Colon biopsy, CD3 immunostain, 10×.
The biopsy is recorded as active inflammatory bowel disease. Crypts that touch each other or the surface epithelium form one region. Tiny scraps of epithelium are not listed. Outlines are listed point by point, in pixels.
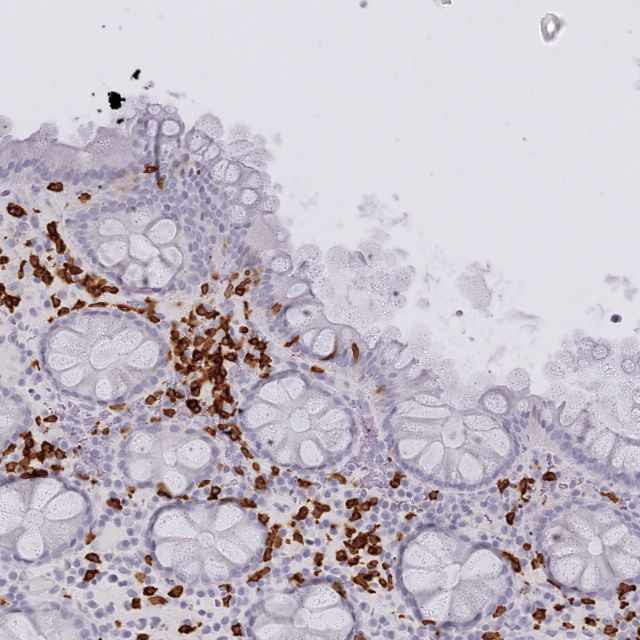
Epithelium:
0,116 0,189 113,188 67,219 87,264 126,297 159,299 190,297 230,271 270,337 367,394 378,446 422,484 489,488 541,445 639,493 639,350 575,340 545,364 545,392 531,391 522,368 522,387 479,391 424,337 371,326 375,303 359,307 326,280 319,246 296,247 278,214 267,149 245,136 226,144 213,113 188,127 149,102 123,125 80,126 73,142 52,122 16,137
0,379 0,456 13,451 27,437 34,424 35,408 16,389 9,387
40,335 37,355 46,380 85,408 123,407 155,390 172,364 164,334 127,309 85,305
265,373 242,393 237,411 256,458 315,476 354,454 362,435 356,412 322,377 296,364
86,491 58,472 43,469 1,478 0,493 15,494 27,512 31,510 40,486 50,482 59,486 59,496 78,498 80,509 69,517 47,520 46,528 40,533 42,549 33,557 23,554 23,538 27,533 23,524 0,533 0,561 9,565 42,566 82,551 99,536 102,526
129,429 118,445 117,469 134,489 165,501 142,534 145,558 155,572 188,589 233,584 270,560 275,534 247,500 191,495 208,486 223,466 221,448 204,429 156,418
533,518 535,552 552,588 601,603 639,589 639,521 631,511 604,499 570,496
94,639 84,617 63,601 0,614 0,639
362,617 339,577 317,574 261,594 244,613 248,639 355,639
421,522 399,544 393,567 395,588 416,621 437,633 465,633 502,613 517,592 510,556 444,518
Epithelium makes up about 60% of the tissue, in 10 regions, 6 cut by the border.